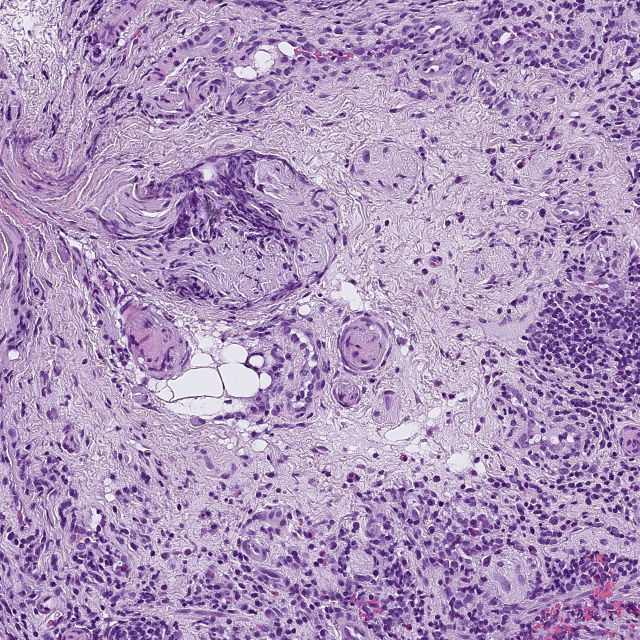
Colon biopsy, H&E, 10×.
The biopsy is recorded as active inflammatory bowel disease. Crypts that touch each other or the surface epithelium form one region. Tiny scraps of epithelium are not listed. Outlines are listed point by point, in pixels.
There is no epithelium in this field.